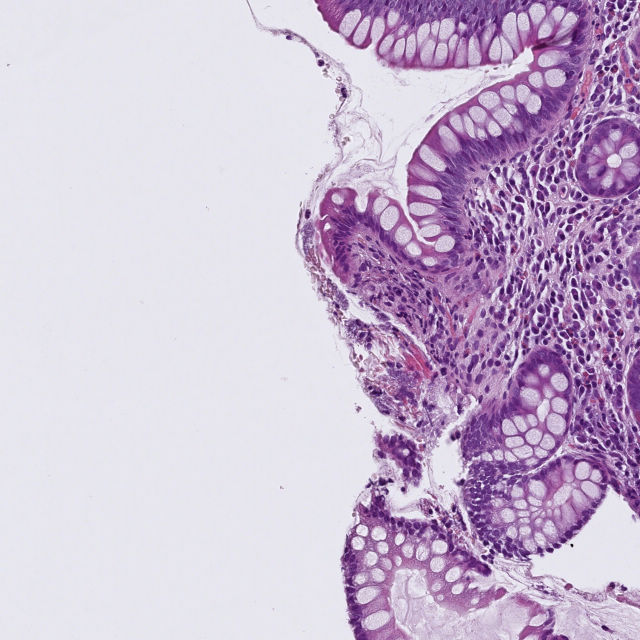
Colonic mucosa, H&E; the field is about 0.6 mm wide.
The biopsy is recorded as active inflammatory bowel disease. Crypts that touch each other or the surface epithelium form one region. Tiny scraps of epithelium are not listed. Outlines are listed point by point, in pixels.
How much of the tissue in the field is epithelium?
About 45%.
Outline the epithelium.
314,0 349,45 372,44 395,69 495,69 530,50 525,71 489,85 432,127 408,164 404,206 374,187 361,210 357,190 333,187 319,207 325,261 343,281 359,276 360,238 367,236 429,275 459,271 467,251 468,186 485,166 526,150 553,128 589,50 588,1
622,119 610,119 599,126 576,163 581,187 598,198 615,198 639,186 639,130
558,353 542,348 531,354 506,399 489,401 462,425 460,448 469,464 462,502 473,530 488,546 486,563 438,524 396,516 380,494 357,506 358,521 342,557 356,639 411,639 392,606 399,571 417,570 443,607 462,614 481,610 505,592 479,585 492,574 498,556 526,562 532,555 551,554 601,506 614,482 604,461 576,453 552,459 571,429 574,380
639,353 627,377 628,398 633,414 639,423
379,434 376,437 378,446 395,462 406,480 418,479 422,470 414,444 401,434
510,599 526,612 526,622 518,639 569,639 556,633 556,619 549,608 523,594 515,594